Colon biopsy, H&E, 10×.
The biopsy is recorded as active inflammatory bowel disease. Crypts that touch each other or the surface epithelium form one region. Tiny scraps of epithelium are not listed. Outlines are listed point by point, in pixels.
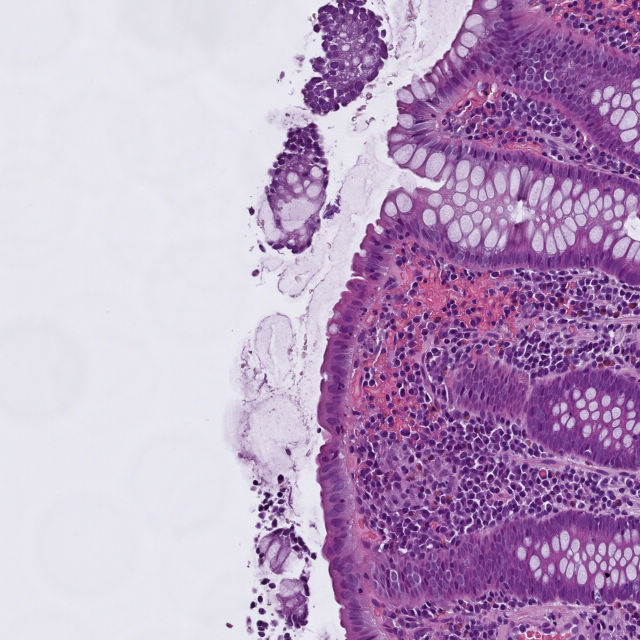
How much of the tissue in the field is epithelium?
About 50%.
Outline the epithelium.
312,123 289,129 284,150 269,172 271,182 266,191 278,233 275,246 297,254 309,247 320,228 330,180 321,138
363,0 336,0 318,11 313,29 322,34 325,55 311,60 317,75 303,91 317,114 337,111 359,97 388,57 382,19
528,0 475,0 451,47 397,93 389,156 442,185 388,194 326,327 316,476 322,553 345,639 385,639 380,613 388,606 485,591 543,603 639,603 639,516 571,510 508,522 449,551 389,555 363,541 356,523 355,345 401,246 428,245 479,271 602,270 639,286 639,240 625,227 639,220 638,183 522,149 453,140 441,129 447,109 476,88 497,86 558,106 600,147 639,168 639,61 558,26
447,383 451,403 522,419 533,438 559,455 614,470 639,469 639,381 586,368 531,387 515,371 479,358
310,550 292,526 280,528 265,535 260,541 256,554 259,566 267,564 272,572 281,575 289,569 292,560 301,560 310,553
303,575 284,577 273,597 277,604 275,611 278,616 296,627 304,625 309,615 311,590 308,579